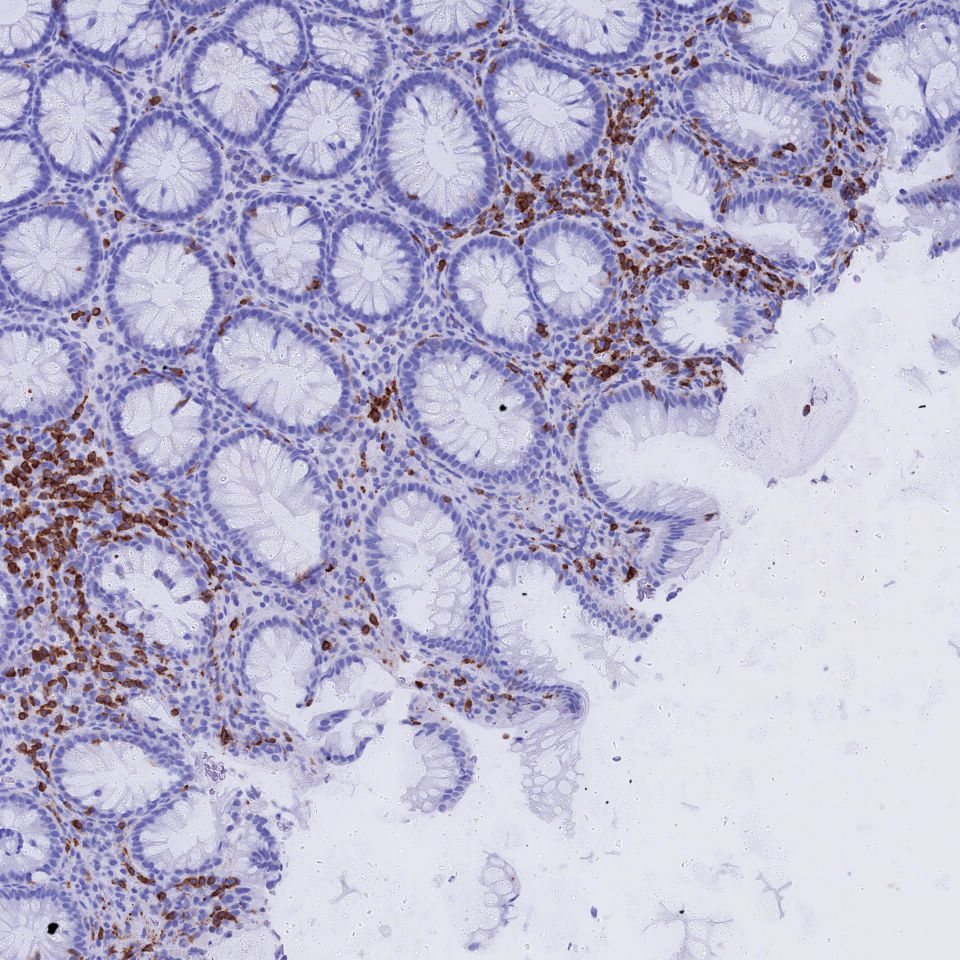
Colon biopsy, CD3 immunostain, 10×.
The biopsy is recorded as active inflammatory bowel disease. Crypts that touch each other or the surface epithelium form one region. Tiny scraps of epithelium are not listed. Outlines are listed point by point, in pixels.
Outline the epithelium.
22,0 24,14 0,22 0,174 10,191 22,178 30,185 0,199 0,211 38,197 54,174 88,181 113,161 121,196 139,216 169,223 207,211 223,184 223,161 194,123 157,110 129,130 127,98 102,69 65,60 36,73 14,63 59,32 86,56 126,70 146,67 170,42 170,20 158,1; excluding 149,147 157,150 163,155 172,152 177,154 180,169 175,176 175,181 169,178 163,178 156,172 146,175 140,170 139,162
167,0 181,12 193,16 210,14 228,6 234,0
181,84 229,143 259,144 291,177 332,181 363,153 372,111 364,86 391,63 382,32 358,18 381,19 400,0 409,35 430,46 462,45 492,30 507,0 325,0 345,16 302,16 287,0 247,0 195,44; excluding 233,63 256,75 261,82 258,86 243,87 236,91 232,105 225,109 220,105 221,94 226,85 222,68 227,63
416,73 384,101 376,179 412,216 443,228 462,226 481,214 498,186 489,133 456,80 441,72; excluding 412,123 417,124 423,135 430,127 448,129 457,152 470,161 467,181 460,183 455,193 447,191 441,195 434,185 426,187 413,173 414,155 406,145 406,134
500,56 489,66 482,92 487,115 506,150 527,168 544,173 566,172 587,161 607,123 608,106 600,87 579,71 528,49; excluding 523,80 532,88 537,83 543,84 545,96 563,110 565,119 561,125 564,132 561,135 546,126 540,133 533,131 532,128 538,124 528,112 516,108 520,102 519,94 522,90 521,82
513,0 519,24 561,53 594,63 632,58 644,49 654,23 648,0 609,0 602,16 580,15 566,5 556,8 539,0
636,140 628,165 633,184 657,217 679,230 697,232 707,228 704,220 687,213 672,200 669,178 678,173 688,175 687,189 705,198 710,218 723,227 746,222 755,226 793,225 817,249 807,258 790,240 770,241 763,252 769,267 806,276 815,293 835,286 842,275 837,264 847,238 846,216 835,202 790,187 733,188 692,137 667,123 651,126
656,0 668,9 682,14 699,13 715,6 723,0
738,0 727,16 725,34 733,49 763,72 710,62 686,78 681,101 697,127 737,159 772,175 801,174 829,149 829,110 790,80 821,69 834,53 829,5 788,0 796,32 782,49 786,56 773,61 773,47 763,37 779,11 759,0; excluding 739,114 746,113 754,117 762,116 768,123 768,133 764,135 752,128 745,129 739,122
835,0 843,8 860,17 882,15 894,10 907,0 886,0 884,2 882,0
931,3 895,18 853,63 850,86 885,165 901,175 914,173 959,128 959,7; excluding 883,49 891,53 897,50 902,60 895,66 896,72 905,77 913,76 915,78 915,86 919,93 921,107 912,109 908,113 913,117 916,126 910,132 905,132 893,126 895,119 900,115 900,110 898,108 888,113 886,108 879,103 880,97 878,92 883,86 884,81 878,74 878,63 883,59
86,213 70,205 53,204 0,225 0,312 11,294 30,305 60,311 93,292 103,250 96,226; excluding 69,238 72,242 64,257 65,264 57,265 52,269 41,268 38,275 32,278 30,271 39,265 35,255 24,242 28,233 41,229 46,236 55,231 57,234
113,256 105,307 129,346 170,362 202,349 214,389 292,436 320,437 347,418 353,394 344,358 284,315 244,308 220,321 222,273 194,239 147,234; excluding 236,370 239,368 255,370 264,359 269,359 271,356 275,356 280,364 286,364 293,356 297,355 304,362 308,362 310,368 321,377 319,381 310,385 311,388 331,389 336,393 336,400 321,400 309,394 302,400 278,400 274,394 269,393 267,384 254,388 245,383 241,374 237,373; excluding 135,256 149,262 160,254 169,257 177,254 178,260 185,263 183,272 186,275 203,276 210,298 200,316 188,320 171,333 164,328 153,331 145,317 155,304 148,298 139,299 134,295 139,282 131,273 131,261
243,210 242,261 270,295 307,304 326,293 337,310 368,325 394,322 417,301 423,261 388,215 358,210 330,233 318,207 300,195 271,193
598,230 555,220 533,230 521,248 496,236 474,238 448,266 448,297 461,318 494,345 534,353 550,326 587,327 614,298 619,259; excluding 473,269 494,270 497,280 506,289 513,289 517,297 524,299 527,305 512,321 505,322 499,317 489,324 486,322 488,304 482,287 483,277 473,273; excluding 560,246 566,246 570,256 578,257 587,265 596,266 598,268 595,273 587,278 587,283 593,286 593,290 596,293 595,296 590,294 583,286 572,290 564,290 561,288 554,276 555,270 560,265 560,255 558,251
959,141 949,174 923,185 905,188 894,198 894,202 907,212 901,226 884,225 876,215 874,204 865,203 859,208 856,216 858,245 870,252 876,246 875,256 881,260 887,255 890,243 902,241 907,231 920,235 923,228 931,231 927,254 932,260 959,249
1,326 0,418 39,427 68,417 88,385 88,360 80,344 38,324; excluding 19,343 23,346 22,360 24,363 29,365 29,369 24,373 23,379 20,382 16,383 13,379 12,368 18,362 10,354 10,350 16,344
124,385 109,409 121,466 156,484 196,472 212,526 260,577 291,591 316,587 341,517 309,456 257,429 213,444 210,402 174,374; excluding 234,451 239,454 240,461 247,463 253,470 261,461 263,452 290,474 296,465 302,469 303,474 293,481 287,481 275,498 292,517 313,511 317,514 318,553 312,562 290,565 280,551 267,555 261,550 260,545 269,540 265,531 271,525 248,519 240,513 241,505 231,500 225,473 226,467 232,464; excluding 160,385 167,386 174,396 165,412 170,424 170,431 165,437 167,441 165,448 161,444 159,434 153,427 150,426 132,434 129,426 134,420 135,411 140,404 147,403 152,406 155,403 156,387
416,345 400,368 399,390 421,444 469,480 526,486 549,447 545,402 516,367 460,338; excluding 431,381 438,378 441,370 454,369 461,377 461,383 457,388 463,394 467,395 475,384 478,384 481,390 490,391 499,402 497,408 501,418 496,422 499,432 508,439 511,432 517,430 519,424 524,421 528,424 527,442 507,450 498,448 492,455 487,456 481,447 474,448 468,440 462,440 458,435 446,439 444,434 460,423 459,412 456,409 448,411 454,404 452,400 437,400 432,395
721,388 711,392 678,392 642,382 612,390 590,410 577,436 577,459 593,498 620,521 655,531 652,550 639,569 636,597 640,602 653,599 659,589 686,580 706,547 727,524 717,497 697,486 652,481 639,489 632,486 624,492 617,491 615,495 612,488 618,482 602,479 603,471 596,468 600,449 597,437 602,432 619,437 617,424 625,422 635,447 649,437 671,432 707,438 715,433 723,418 726,393
658,281 645,310 650,338 673,355 714,356 741,369 759,346 759,321 751,303 702,272 680,270; excluding 666,313 677,310 688,303 691,298 698,302 712,302 718,310 716,320 724,329 727,338 720,344 710,345 702,342 694,348 691,347 694,343 693,340 683,342 689,336 687,334 675,339 668,339 665,337 665,333 674,329 675,319 672,315
239,481 240,486 257,498 267,489 273,490 275,487 275,484 272,481 269,481 265,485 262,485 257,478 255,477 250,478 244,475 241,477
394,481 365,517 363,563 388,645 402,650 413,644 496,680 511,693 554,702 557,710 552,718 525,737 511,739 509,749 522,764 529,765 550,750 568,749 587,716 587,692 561,677 566,669 557,669 555,658 537,654 521,628 514,629 510,621 497,622 493,616 505,609 491,589 512,589 522,582 522,573 533,576 536,567 542,577 551,572 553,592 568,590 580,608 576,618 583,630 572,638 585,649 585,660 605,661 613,690 635,674 624,661 614,659 616,651 608,654 604,642 611,637 645,642 663,615 648,617 624,599 605,600 567,563 540,549 508,552 487,567 474,523 451,496 423,481; excluding 419,548 428,558 430,565 425,566 425,572 429,578 436,570 443,571 442,574 434,578 437,587 432,592 438,600 444,596 453,596 450,605 439,605 436,601 434,603 433,612 429,618 433,626 430,629 426,629 424,633 407,621 404,621 398,614 402,609 401,602 404,598 400,592 410,590 411,593 414,594 416,591 422,591 427,584 423,581 420,584 406,583 391,586 389,580 392,574 403,575 401,568 403,559 400,554 405,552 414,557 418,555; excluding 389,523 393,521 409,527 413,527 415,524 418,525 423,522 425,522 427,525 423,528 423,533 420,536 418,542 415,543 410,539 394,534
0,567 0,669 19,635 22,615 13,584
94,552 87,589 127,640 160,661 184,666 206,653 217,634 218,607 184,552 142,533; excluding 120,582 131,581 132,578 128,577 128,574 141,574 146,579 154,579 158,581 167,591 175,604 182,605 187,604 191,601 197,601 203,605 204,610 200,613 187,610 184,616 188,616 192,619 192,621 189,623 186,623 178,618 175,621 179,627 183,628 183,632 179,634 175,630 173,621 168,619 164,615 159,605 153,604 146,607 144,603 135,596 126,585 122,585
275,615 260,620 243,636 238,650 237,672 247,707 257,716 259,723 290,734 295,731 294,728 268,710 269,706 264,697 271,697 271,693 260,690 257,686 268,679 266,675 258,673 257,664 262,654 270,652 265,633 270,631 279,645 289,643 285,653 288,660 298,650 304,653 303,665 293,673 294,683 302,692 296,705 299,709 308,708 318,701 328,681 338,695 348,693 353,676 366,671 367,657 362,653 349,653 326,663 317,641 306,629 290,618
55,751 51,772 66,802 100,821 138,820 130,854 148,876 178,882 226,870 271,895 282,883 282,846 264,815 265,793 250,784 220,795 176,739 85,731; excluding 208,797 211,813 215,818 212,823 214,828 212,838 208,842 199,841 187,851 175,856 168,847 166,836 174,832 177,827 183,826 184,809 194,812 200,799; excluding 169,777 166,782 160,780 152,789 143,789 138,794 133,793 125,785 116,801 105,808 103,805 110,799 116,787 109,787 106,783 73,782 73,779 83,772 79,767 79,761 85,757 100,757 105,750 109,750 124,765 127,763 124,755 134,749 140,751 150,766 164,770
390,693 367,692 353,706 314,715 306,734 312,744 295,756 304,777 309,779 313,768 341,767 356,762 367,745 384,731 386,724 377,718 377,714 386,705
416,694 400,724 411,728 412,746 421,755 426,772 408,789 403,800 423,815 453,810 475,782 478,757 466,734 443,716 429,698
1,792 0,959 85,959 89,918 72,892 50,881 67,849 60,825 28,793
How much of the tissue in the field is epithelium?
About 55%.